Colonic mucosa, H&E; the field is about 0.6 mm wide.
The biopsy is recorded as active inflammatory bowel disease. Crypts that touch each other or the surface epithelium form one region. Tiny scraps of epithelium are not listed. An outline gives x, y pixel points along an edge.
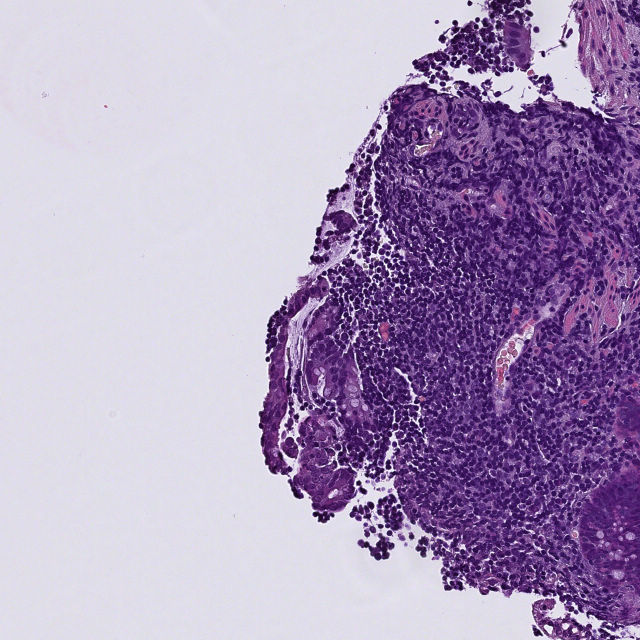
Epithelium:
(516, 12) (507, 20) (503, 41) (511, 61) (525, 70) (531, 66) (533, 58) (531, 32) (523, 14)
(325, 215) (324, 219) (326, 222) (343, 232) (352, 230) (356, 225) (356, 220) (345, 210) (336, 210)
(323, 279) (314, 286) (300, 289) (289, 299) (276, 345) (269, 356) (269, 391) (260, 413) (261, 443) (268, 462) (278, 468) (284, 468) (286, 465) (284, 455) (293, 458) (298, 456) (298, 446) (291, 437) (287, 437) (281, 443) (278, 441) (280, 425) (286, 411) (285, 348) (290, 323) (311, 300) (322, 298) (327, 294) (329, 283)
(327, 303) (305, 325) (306, 379) (316, 394) (333, 404) (342, 423) (374, 432) (378, 429) (378, 409) (364, 393) (355, 356) (343, 352) (333, 339) (338, 328) (337, 310)
(318, 410) (299, 428) (300, 437) (304, 441) (304, 451) (295, 481) (309, 495) (316, 508) (336, 513) (343, 510) (354, 498) (355, 476) (347, 469) (336, 469) (328, 463) (328, 453) (337, 437) (337, 430) (328, 412)
(638, 470) (600, 487) (585, 504) (579, 524) (584, 556) (600, 584) (621, 599) (639, 594)
(628, 399) (623, 401) (618, 408) (617, 428) (626, 436) (639, 436) (639, 401)
Epithelium makes up about 10% of the tissue, in 7 regions, 2 cut by the border.